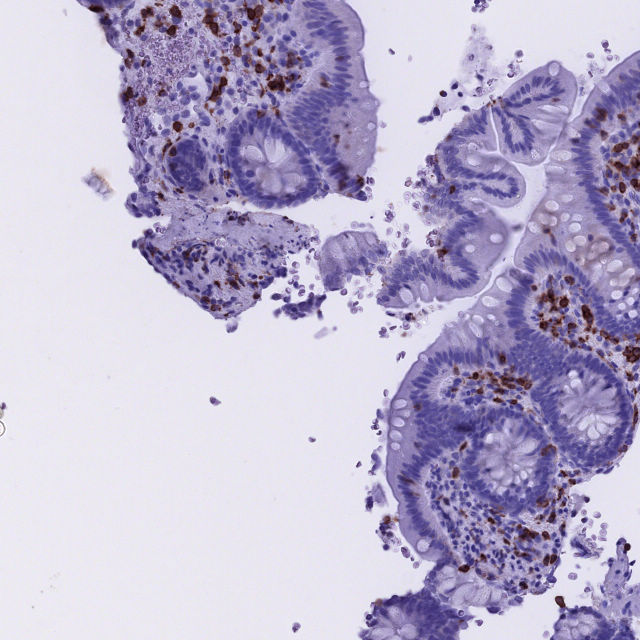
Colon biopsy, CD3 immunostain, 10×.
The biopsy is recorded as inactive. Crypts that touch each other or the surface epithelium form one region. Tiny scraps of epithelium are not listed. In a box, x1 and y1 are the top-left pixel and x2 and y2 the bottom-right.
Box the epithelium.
x1=225 y1=0 x2=378 y2=208
x1=359 y1=52 x2=639 y2=639
x1=168 y1=140 x2=208 y2=191
x1=319 y1=230 x2=387 y2=292
x1=551 y1=606 x2=639 y2=639
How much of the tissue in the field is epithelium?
About 50%.